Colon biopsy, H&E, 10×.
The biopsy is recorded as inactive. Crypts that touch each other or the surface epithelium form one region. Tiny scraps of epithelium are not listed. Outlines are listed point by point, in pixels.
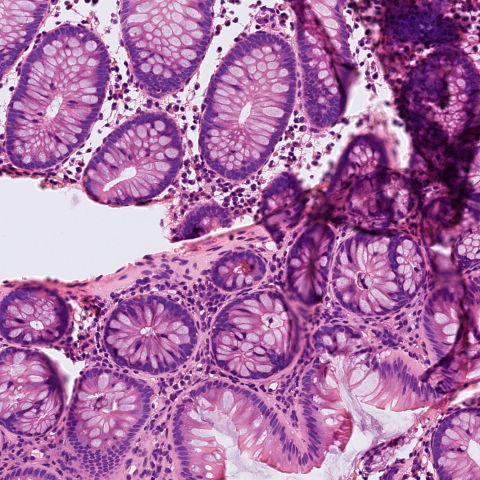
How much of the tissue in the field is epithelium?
About 65%.
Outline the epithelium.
(51, 0) (0, 0) (0, 78) (29, 48) (49, 13)
(82, 25) (65, 24) (49, 32) (20, 71) (7, 107) (5, 151) (24, 171) (38, 172) (65, 161) (84, 144) (97, 121) (112, 63) (101, 38)
(169, 116) (143, 112) (105, 139) (84, 172) (83, 188) (91, 200) (113, 208) (146, 207) (171, 185) (185, 152) (179, 128)
(121, 0) (122, 40) (134, 75) (150, 95) (179, 91) (199, 69) (212, 41) (216, 0)
(349, 0) (286, 0) (295, 14) (297, 53) (282, 37) (258, 32) (222, 59) (206, 91) (198, 138) (215, 172) (238, 182) (268, 161) (293, 112) (298, 64) (311, 124) (326, 129) (340, 121) (359, 74) (345, 15)
(453, 0) (392, 0) (384, 16) (392, 43) (431, 49) (407, 83) (409, 174) (393, 167) (384, 140) (359, 134) (311, 206) (321, 213) (346, 191) (345, 210) (367, 222) (418, 214) (421, 242) (396, 228) (367, 227) (339, 244) (329, 225) (313, 225) (286, 261) (286, 288) (297, 302) (313, 306) (332, 294) (346, 310) (376, 320) (413, 300) (430, 271) (451, 279) (479, 264) (479, 211) (468, 204) (479, 205) (479, 72) (458, 50) (461, 34) (447, 15)
(230, 211) (216, 202) (202, 204) (177, 227) (175, 236) (178, 240) (190, 242) (218, 230) (230, 229) (234, 222)
(264, 260) (251, 250) (232, 250) (213, 264) (210, 271) (211, 279) (216, 286) (227, 292) (238, 292) (254, 287) (266, 273) (267, 267)
(288, 172) (278, 176) (262, 192) (259, 203) (261, 224) (278, 243) (300, 223) (310, 195) (301, 180)
(24, 282) (0, 302) (0, 334) (11, 344) (0, 352) (0, 425) (16, 436) (42, 439) (63, 420) (84, 477) (117, 479) (151, 415) (153, 391) (123, 372) (93, 367) (80, 375) (69, 398) (57, 365) (38, 348) (52, 347) (69, 332) (72, 310) (57, 289)
(121, 302) (106, 320) (102, 336) (106, 351) (117, 364) (157, 376) (174, 372) (188, 362) (199, 333) (185, 308) (156, 295)
(479, 272) (442, 284) (428, 298) (422, 327) (431, 358) (423, 366) (399, 354) (383, 354) (348, 325) (319, 329) (310, 340) (314, 359) (301, 381) (297, 433) (256, 391) (220, 379) (193, 389) (172, 416) (175, 479) (227, 479) (226, 454) (207, 433) (212, 429) (225, 432) (240, 450) (280, 472) (305, 474) (320, 467) (328, 454) (346, 446) (353, 432) (342, 390) (352, 395) (370, 376) (377, 378) (367, 396) (370, 403) (395, 412) (436, 410) (476, 387)
(276, 290) (262, 289) (235, 297) (215, 321) (210, 338) (212, 357) (219, 368) (237, 379) (269, 380) (291, 365) (302, 349) (304, 327)
(0, 477) (0, 479) (61, 479) (40, 466) (19, 467)
(479, 395) (463, 400) (432, 436) (432, 464) (438, 479) (479, 479) (479, 466) (468, 453) (471, 441) (479, 445)